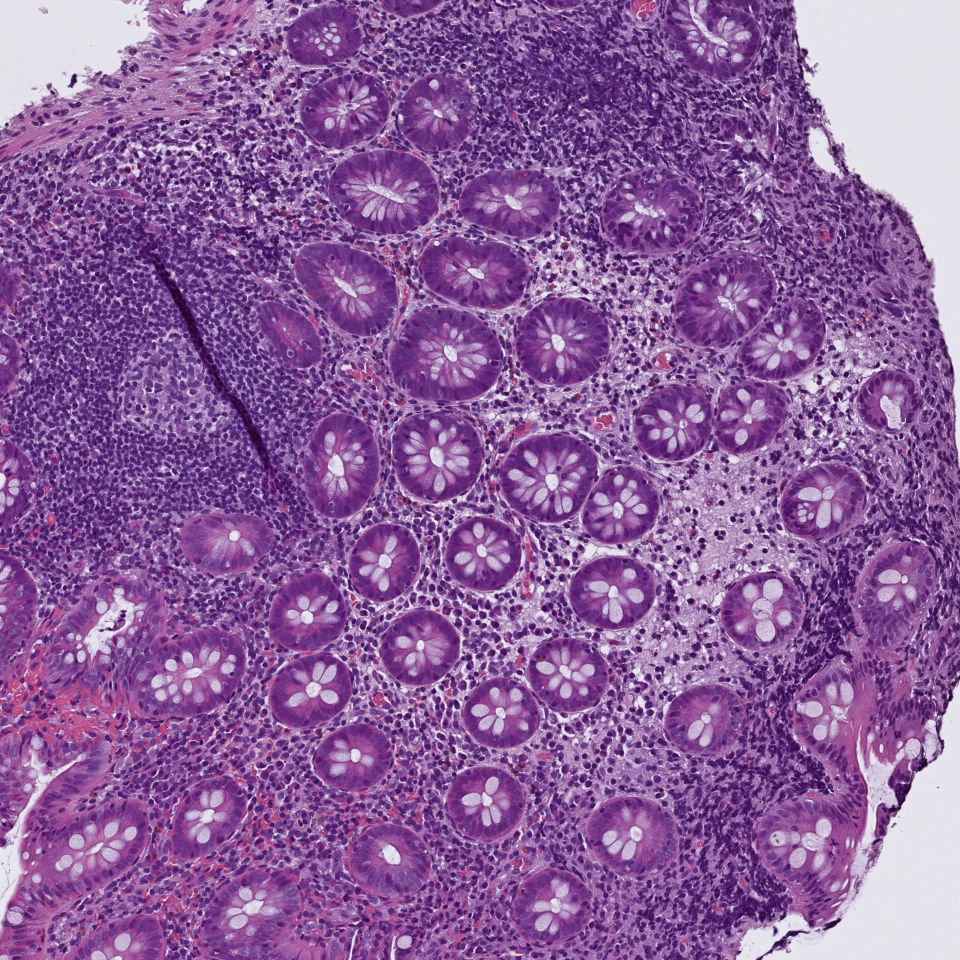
Colon biopsy, H&E, 10×.
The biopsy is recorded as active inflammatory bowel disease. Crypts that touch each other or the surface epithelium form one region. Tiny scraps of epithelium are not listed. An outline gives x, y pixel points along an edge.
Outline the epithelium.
352,9 326,5 298,19 287,33 293,59 304,66 325,67 351,57 362,42 358,17
374,77 352,73 313,88 300,109 309,135 329,147 343,148 375,134 387,121 390,104
382,6 388,11 395,13 399,16 409,16 429,11 438,6 444,0 379,0
443,74 430,75 419,81 405,96 401,106 404,132 412,142 429,152 445,150 462,142 473,120 474,103 469,89 460,80
669,0 665,39 681,62 728,80 753,61 762,41 758,20 763,0
306,247 299,255 296,274 335,325 351,334 371,336 392,322 399,293 393,276 380,263 339,244
330,180 329,197 340,214 369,232 397,235 426,224 439,206 439,188 432,172 406,153 354,156
420,261 421,273 432,290 480,309 502,309 522,296 529,272 525,262 511,248 460,237 442,239 431,246
465,189 461,211 467,219 520,239 542,233 560,205 554,183 532,170 488,173
664,168 626,175 606,196 602,222 625,251 671,252 699,227 701,209 695,192
682,285 675,309 681,333 707,348 725,347 748,333 739,357 759,377 794,377 813,363 823,344 823,316 806,301 788,303 758,325 772,305 776,285 770,271 747,253 719,257
0,332 0,395 16,380 20,369 18,346 11,338
0,260 0,307 12,302 18,289 17,280
264,306 259,321 276,356 289,366 306,368 315,364 321,356 322,344 313,324 282,303
412,317 390,355 398,386 413,397 449,403 472,399 494,384 503,354 486,324 451,308
575,298 541,304 520,326 517,355 524,370 540,382 576,384 609,362 611,336 606,320
787,401 769,384 746,382 725,390 714,411 707,395 690,386 672,385 647,400 635,417 634,432 645,451 662,460 693,455 713,433 729,452 745,454 775,436 787,416
884,370 862,387 857,409 866,424 893,434 906,430 916,420 923,403 911,378 901,372
0,439 0,474 4,477 0,486 0,527 21,517 36,501 39,493 39,479 36,470 23,452 13,444
347,414 334,415 319,427 303,460 309,498 322,514 335,519 357,512 379,477 372,432
425,413 398,429 394,437 395,466 401,483 411,494 429,502 442,502 464,493 473,484 483,463 483,449 470,425 449,415
500,470 503,495 518,512 557,523 583,509 584,526 594,539 606,545 638,539 652,527 660,509 655,487 635,468 610,470 595,485 599,466 595,454 564,434 540,435 521,443
849,468 824,464 796,478 781,502 787,528 805,538 822,539 849,527 862,514 866,495 861,479
0,553 0,678 14,670 28,649 36,628 38,601 34,582 21,563
39,660 42,675 62,695 159,718 220,706 246,667 240,641 218,629 167,643 159,592 133,574 99,583
185,528 181,541 191,561 200,569 218,575 253,565 267,552 273,539 262,520 244,513 213,514 193,520
324,575 296,578 280,592 270,618 270,633 277,642 295,651 309,651 327,644 343,631 348,619 348,605 337,587
393,524 369,530 350,558 356,589 373,601 388,601 406,592 416,580 421,563 413,537
433,611 417,610 406,614 394,623 383,640 381,657 386,669 394,678 411,686 422,686 440,679 452,668 460,652 456,631 445,618
475,517 462,523 452,534 446,564 455,579 467,587 483,592 493,591 506,585 516,574 522,559 522,546 517,535 497,520
544,643 528,666 529,681 540,697 565,712 596,703 608,686 608,667 600,652 579,639
608,556 590,563 578,573 570,587 570,599 577,614 589,624 612,631 624,630 647,614 656,595 656,584 652,574 637,560
775,572 742,579 722,603 721,619 728,634 754,651 780,647 799,627 802,600 795,586
917,544 890,547 868,568 857,599 864,627 857,651 838,656 817,672 792,708 795,732 836,776 836,792 780,801 756,836 767,865 788,885 797,911 812,928 834,915 851,887 870,805 861,765 875,757 891,767 887,784 894,800 876,810 874,836 880,838 905,802 915,776 937,760 945,746 934,704 913,688 893,659 893,652 914,633 937,584 938,567
85,726 35,724 0,741 0,850 39,778 56,774 22,826 21,874 1,923 0,959 43,959 50,916 120,875 147,841 149,822 136,801 68,812 102,778 109,759 98,733
339,660 316,654 284,668 270,693 270,703 278,718 291,727 306,729 339,713 352,693 349,671
365,724 354,724 332,734 318,750 315,766 333,786 362,791 386,774 393,756 388,739
470,769 456,779 448,795 451,818 458,829 478,840 499,838 519,822 525,804 523,790 503,770 495,767
500,677 485,682 468,698 462,716 476,739 504,749 524,743 534,735 540,722 540,711 524,685
705,684 689,689 671,704 665,726 679,749 712,755 732,745 744,724 745,712 732,690
236,782 218,778 201,783 182,802 173,821 174,856 184,861 202,857 238,828 247,803
201,923 201,959 417,959 423,943 415,925 379,921 308,944 296,934 302,905 298,885 283,869 236,879
382,824 352,843 349,868 369,890 398,898 420,888 431,862 426,846 415,834 399,825
558,870 535,874 522,887 514,905 517,928 532,942 552,945 581,930 589,918 591,893 576,877
594,814 587,828 588,844 611,868 635,876 664,867 674,858 678,847 675,824 654,802 621,797
164,937 151,917 126,918 96,931 64,959 161,959
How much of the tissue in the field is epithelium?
About 35%.